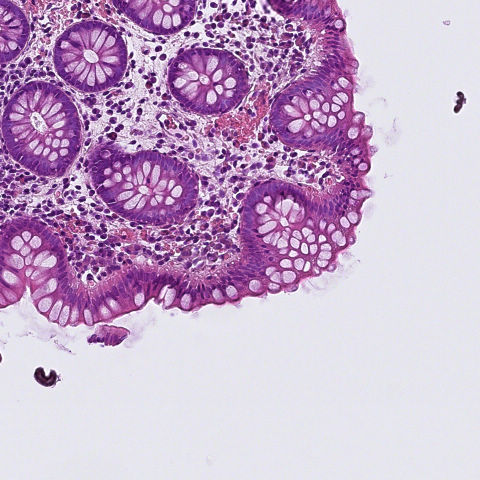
Colonic mucosa, H&E; the field is about 0.4 mm wide.
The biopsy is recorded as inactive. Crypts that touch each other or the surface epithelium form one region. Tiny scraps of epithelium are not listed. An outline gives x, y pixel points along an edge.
Epithelium makes up about 55% of the tissue, in 7 regions, 4 cut by the border.
Epithelium:
336,0 268,0 316,39 312,66 275,99 269,121 287,146 324,152 337,167 335,184 322,192 283,179 256,185 241,209 237,256 209,276 130,264 113,279 87,286 74,276 50,228 35,218 18,218 0,237 0,310 28,291 52,323 84,324 94,330 92,343 113,347 128,335 113,321 150,300 187,313 290,292 303,282 304,271 328,271 355,240 370,194 366,182 373,156 372,132 354,108 358,64
0,0 0,63 6,63 23,52 30,35 30,22 12,1
33,81 6,103 1,132 11,155 38,175 57,178 78,156 82,124 64,91 51,83
85,20 68,28 55,42 53,62 69,85 83,93 96,94 121,80 129,53 116,28 99,20
110,0 118,11 139,27 162,36 183,30 192,21 198,7 198,0
179,53 170,63 168,85 185,110 204,117 218,116 238,106 248,94 249,75 230,52 193,47
90,154 89,173 96,191 127,220 145,226 171,225 198,203 197,177 186,164 167,154 128,152 112,143 98,146